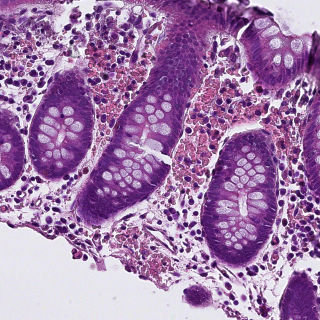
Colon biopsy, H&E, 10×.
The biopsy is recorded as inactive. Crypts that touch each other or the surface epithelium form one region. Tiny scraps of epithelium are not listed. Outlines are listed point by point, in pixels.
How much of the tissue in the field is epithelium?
About 40%.
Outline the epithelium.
76,71 56,77 35,113 26,145 11,117 0,113 0,191 22,175 26,145 36,170 54,181 69,175 86,156 93,141 94,110 85,81
0,9 10,11 19,6 71,4 78,0 0,0
110,0 158,11 165,18 165,31 147,82 119,118 76,199 76,209 88,225 113,219 163,184 171,168 156,153 170,157 182,134 185,109 203,80 212,36 238,40 254,78 264,86 282,88 299,77 315,81 303,159 309,183 319,196 318,34 286,33 269,11 240,3
257,130 238,134 220,153 201,216 209,249 235,268 260,253 278,214 275,152
184,291 186,301 192,306 201,308 208,306 211,303 211,293 200,285 194,285
294,276 281,298 280,319 319,319 317,296 310,278 305,274